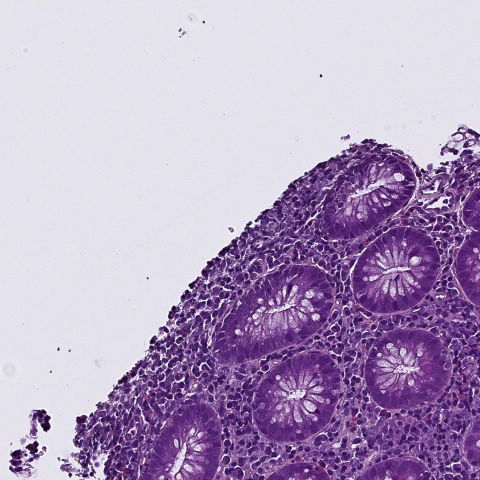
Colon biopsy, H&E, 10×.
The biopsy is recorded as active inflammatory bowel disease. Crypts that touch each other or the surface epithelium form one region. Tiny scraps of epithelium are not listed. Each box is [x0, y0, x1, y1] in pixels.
Epithelium:
[320, 152, 415, 240]
[352, 227, 441, 314]
[455, 189, 479, 306]
[214, 265, 334, 365]
[253, 352, 341, 443]
[364, 330, 450, 410]
[139, 403, 222, 479]
[267, 463, 330, 479]
[358, 459, 433, 479]
[464, 419, 479, 466]
Epithelium makes up about 35% of the tissue, in 10 regions, 5 cut by the border.